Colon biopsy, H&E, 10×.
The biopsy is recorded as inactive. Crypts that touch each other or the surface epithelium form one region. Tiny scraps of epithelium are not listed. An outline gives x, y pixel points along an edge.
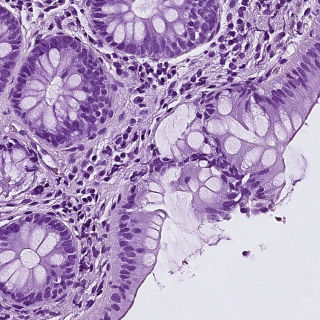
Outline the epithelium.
0,5 0,98 9,84 24,44 20,24 8,9
69,35 41,41 24,62 10,93 18,120 53,148 83,140 114,112 104,66 92,50
319,0 310,32 279,75 258,87 205,92 168,154 132,177 113,218 107,290 78,319 122,319 155,267 165,218 161,208 145,207 161,204 167,187 189,194 196,216 211,223 234,210 256,214 279,198 284,152 319,94
90,4 91,25 111,48 157,60 170,60 205,44 221,15 217,0 93,0
50,213 31,214 0,227 0,293 29,307 62,300 77,272 73,235
16,139 0,143 0,200 30,186 39,167 37,153
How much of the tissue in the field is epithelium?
About 55%.